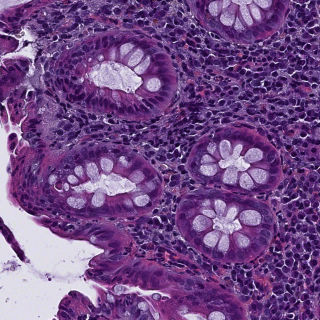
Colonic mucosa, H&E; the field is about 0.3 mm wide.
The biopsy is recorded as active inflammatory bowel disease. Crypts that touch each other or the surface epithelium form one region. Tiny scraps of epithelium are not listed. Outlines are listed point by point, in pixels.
Epithelium makes up about 50% of the tissue, in 4 regions, 3 cut by the border.
Epithelium:
6,60 0,67 0,103 7,103 14,124 22,124 23,137 10,159 10,195 37,225 99,251 85,273 96,285 96,299 71,292 53,319 246,319 228,290 138,259 120,231 89,222 141,215 158,204 162,185 146,161 124,146 99,144 62,153 48,147 49,110 56,97 125,119 159,115 176,86 159,47 113,31 92,35 44,63 24,56
75,0 26,0 9,6 0,15 0,28 4,32 0,33 0,55 12,53 18,48 19,41 9,34 17,33 35,10 53,2
228,127 204,137 190,154 188,169 198,188 179,208 177,222 198,251 235,263 258,255 272,237 275,219 267,203 256,197 275,188 282,165 264,140
189,0 193,10 204,25 223,37 239,43 259,40 270,35 282,21 288,0